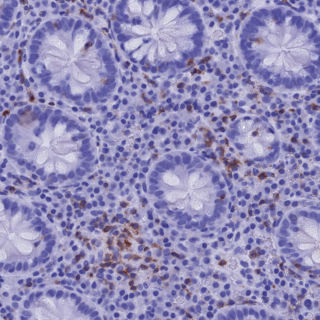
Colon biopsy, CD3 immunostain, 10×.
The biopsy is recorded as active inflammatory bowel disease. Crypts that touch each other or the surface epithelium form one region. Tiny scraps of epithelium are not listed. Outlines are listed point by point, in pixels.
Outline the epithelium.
(17, 0) (0, 0) (0, 38) (10, 27) (17, 8)
(8, 118) (3, 130) (6, 152) (18, 166) (42, 181) (76, 182) (95, 168) (92, 137) (73, 117) (50, 108) (28, 106)
(41, 27) (29, 45) (29, 68) (42, 86) (77, 105) (107, 100) (118, 85) (118, 68) (95, 27) (78, 18) (56, 19)
(116, 6) (112, 27) (129, 59) (144, 71) (174, 74) (191, 66) (201, 55) (205, 25) (189, 3) (121, 0)
(237, 119) (228, 132) (236, 149) (253, 162) (266, 165) (275, 161) (280, 153) (280, 139) (273, 126) (254, 115)
(255, 12) (240, 34) (239, 49) (248, 68) (272, 87) (307, 88) (319, 78) (316, 26) (288, 9)
(0, 197) (0, 272) (24, 274) (41, 268) (54, 252) (56, 233) (34, 208)
(172, 154) (155, 165) (149, 179) (155, 207) (190, 232) (214, 226) (224, 217) (228, 204) (220, 175) (198, 155)
(298, 209) (282, 222) (277, 242) (293, 266) (319, 279) (319, 211)
(21, 309) (21, 319) (102, 319) (97, 308) (77, 294) (59, 288) (33, 293)
(217, 319) (285, 319) (281, 316) (276, 315) (274, 313) (264, 309) (257, 309) (254, 307) (242, 307) (235, 308) (232, 310) (227, 310) (220, 314)
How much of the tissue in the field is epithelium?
About 40%.